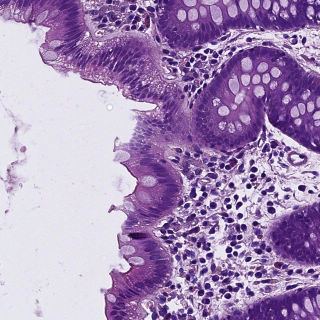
Colon biopsy, H&E, 10×.
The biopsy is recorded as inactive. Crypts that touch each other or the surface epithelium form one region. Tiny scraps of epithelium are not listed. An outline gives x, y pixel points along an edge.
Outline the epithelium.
(0, 0) (0, 15) (46, 30) (44, 61) (115, 85) (133, 100) (154, 106) (137, 113) (125, 146) (125, 165) (136, 181) (126, 198) (118, 237) (128, 268) (111, 276) (106, 319) (144, 319) (145, 301) (171, 274) (172, 261) (154, 227) (175, 208) (183, 183) (165, 159) (166, 147) (231, 150) (255, 140) (269, 121) (319, 154) (319, 74) (283, 51) (260, 46) (242, 50) (203, 91) (188, 116) (180, 89) (164, 77) (153, 46) (142, 37) (95, 43) (79, 0)
(157, 19) (162, 37) (187, 51) (232, 30) (319, 29) (319, 0) (163, 0)
(319, 201) (280, 218) (271, 227) (271, 244) (278, 255) (301, 265) (319, 267)
(319, 286) (260, 299) (216, 319) (319, 319)
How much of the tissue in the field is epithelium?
About 55%.